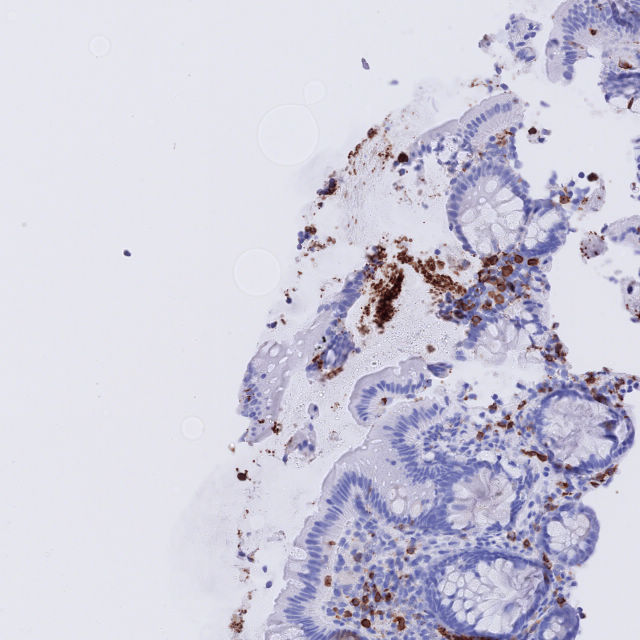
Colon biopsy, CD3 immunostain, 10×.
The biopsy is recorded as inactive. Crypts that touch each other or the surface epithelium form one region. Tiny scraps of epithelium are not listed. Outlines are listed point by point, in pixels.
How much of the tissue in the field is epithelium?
About 50%.
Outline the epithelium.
524,103 519,97 508,93 490,96 472,105 460,117 447,120 422,134 413,143 416,155 427,157 433,153 438,164 454,169 461,153 473,153 492,133 522,121
565,1 554,13 544,47 547,75 570,84 575,64 590,58 588,49 594,47 603,61 599,85 606,102 623,98 626,109 634,111 639,106 639,62 629,52 639,41 639,0
453,181 446,205 449,225 464,250 477,258 543,257 556,253 568,235 562,208 531,197 525,181 507,166 482,162
367,267 346,276 341,288 317,308 308,328 291,340 265,342 250,359 239,393 239,414 249,420 248,443 261,442 277,430 285,392 296,370 302,368 309,379 323,379 344,371 357,353 355,335 346,319 370,281
531,296 514,294 478,316 452,348 450,360 414,356 366,374 353,386 348,409 367,436 338,461 348,465 334,468 325,479 318,510 293,543 305,557 288,560 286,587 264,639 370,639 331,627 316,612 337,536 356,514 376,516 400,529 460,538 502,535 514,528 525,505 524,480 497,462 428,456 420,435 447,413 451,401 446,394 431,401 416,395 432,386 433,377 449,374 456,362 502,365 508,351 517,356 541,351 548,330
528,415 525,427 545,449 545,458 552,467 564,474 579,475 604,468 618,460 633,442 630,422 615,404 598,392 556,389 547,393
550,506 539,529 539,543 545,553 558,562 578,567 591,558 599,540 600,522 589,506 573,502
431,566 423,582 425,600 443,623 467,639 512,639 535,617 551,588 543,563 504,551 467,549
574,609 562,605 548,612 537,625 535,639 576,639 580,631 580,621